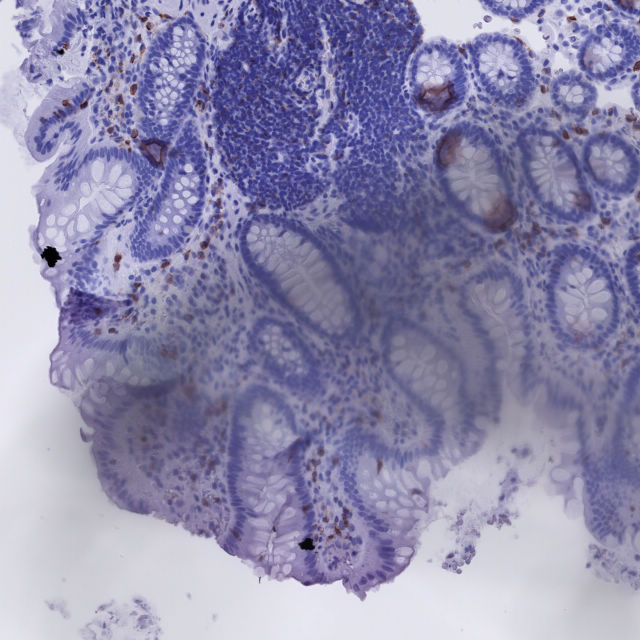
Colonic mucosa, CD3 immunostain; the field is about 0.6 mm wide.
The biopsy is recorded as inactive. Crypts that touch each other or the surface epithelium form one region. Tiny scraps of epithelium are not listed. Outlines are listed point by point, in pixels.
Epithelium makes up about 45% of the tissue, in 15 regions, 6 cut by the border.
Epithelium:
80,0 55,0 48,11 40,0 15,0 17,7 27,12 16,30 28,52 20,70 29,83 36,84 49,75 53,64 66,54 88,23 90,8
189,15 176,16 147,50 137,94 135,148 90,141 85,111 96,91 91,77 54,88 24,134 29,152 50,162 36,187 39,220 31,232 59,309 50,374 57,385 78,396 105,491 128,511 163,520 173,512 139,471 133,423 144,405 175,392 193,372 201,345 194,334 178,327 112,336 98,324 115,308 100,292 113,262 114,229 156,178 162,176 161,186 127,237 138,262 164,259 182,248 205,208 207,158 191,112 207,58 207,36
429,42 411,62 412,98 424,112 444,114 465,99 468,77 455,47 445,42
464,121 447,129 438,141 435,177 456,211 482,229 499,233 512,227 519,216 509,160 486,129
485,33 470,44 476,75 492,102 507,109 521,109 537,91 531,53 517,37
479,0 493,15 517,22 527,18 554,0
517,138 527,188 543,209 562,222 578,224 593,216 588,178 613,195 627,195 637,185 639,151 617,133 599,131 584,143 580,155 544,124 533,124
568,72 558,77 551,85 551,99 555,106 567,116 583,116 595,105 596,91 580,75
635,30 617,23 602,25 594,30 578,50 580,67 598,81 617,77 632,65 639,54 639,34
247,218 240,227 239,250 249,272 306,329 332,344 353,345 365,317 330,244 318,232 279,214
563,244 553,252 544,287 550,331 565,350 601,352 621,325 619,286 598,254
638,241 626,253 624,260 625,264 624,274 628,281 628,288 639,310 639,241
257,319 247,337 250,356 292,396 323,404 328,385 324,359 292,323 271,315
639,359 611,428 598,435 585,396 546,366 524,280 505,262 478,262 449,281 446,303 460,349 406,314 390,314 379,337 381,363 423,431 414,442 394,443 367,424 354,424 330,458 366,534 363,560 345,576 345,588 363,596 408,568 431,520 434,486 482,449 514,400 570,444 589,532 616,552 639,553
253,384 231,403 225,478 233,521 219,543 276,581 327,585 333,578 319,555 305,475 319,431 302,428 281,393